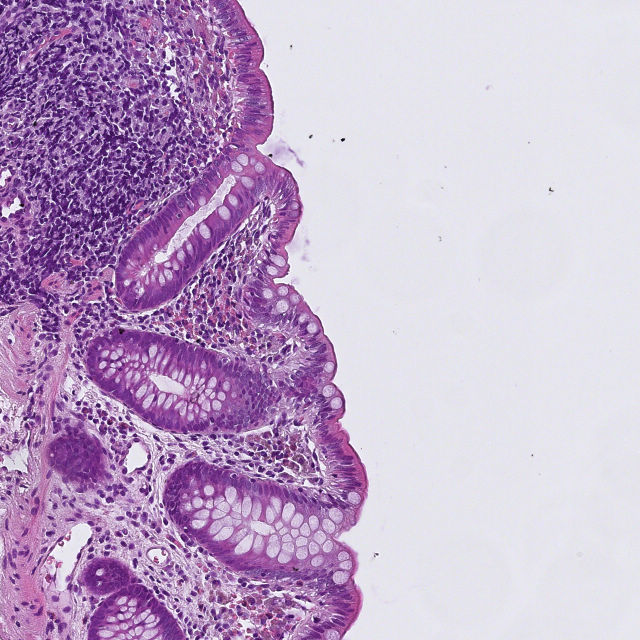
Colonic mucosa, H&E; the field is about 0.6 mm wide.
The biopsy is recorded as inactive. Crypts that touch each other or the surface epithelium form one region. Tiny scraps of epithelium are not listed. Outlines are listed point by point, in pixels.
Epithelium makes up about 35% of the tissue, in 3 regions, 2 cut by the border.
Epithelium:
209,0 229,42 238,111 220,154 128,242 115,268 116,293 139,312 169,301 259,204 269,203 271,229 243,302 256,322 295,342 292,366 271,372 163,334 123,328 98,336 85,365 98,387 174,433 250,431 293,404 310,412 327,475 323,491 257,480 194,458 168,478 162,499 175,525 233,570 258,581 313,585 316,614 296,639 343,639 363,598 355,581 357,555 339,537 359,520 367,473 340,421 346,401 333,381 338,362 322,322 292,285 275,281 289,272 288,247 304,207 292,174 260,151 275,118 272,88 260,67 262,41 239,0
77,426 55,438 45,448 43,459 65,482 87,491 105,481 108,465 98,439
85,569 81,583 103,598 87,639 186,639 172,614 125,564 98,558